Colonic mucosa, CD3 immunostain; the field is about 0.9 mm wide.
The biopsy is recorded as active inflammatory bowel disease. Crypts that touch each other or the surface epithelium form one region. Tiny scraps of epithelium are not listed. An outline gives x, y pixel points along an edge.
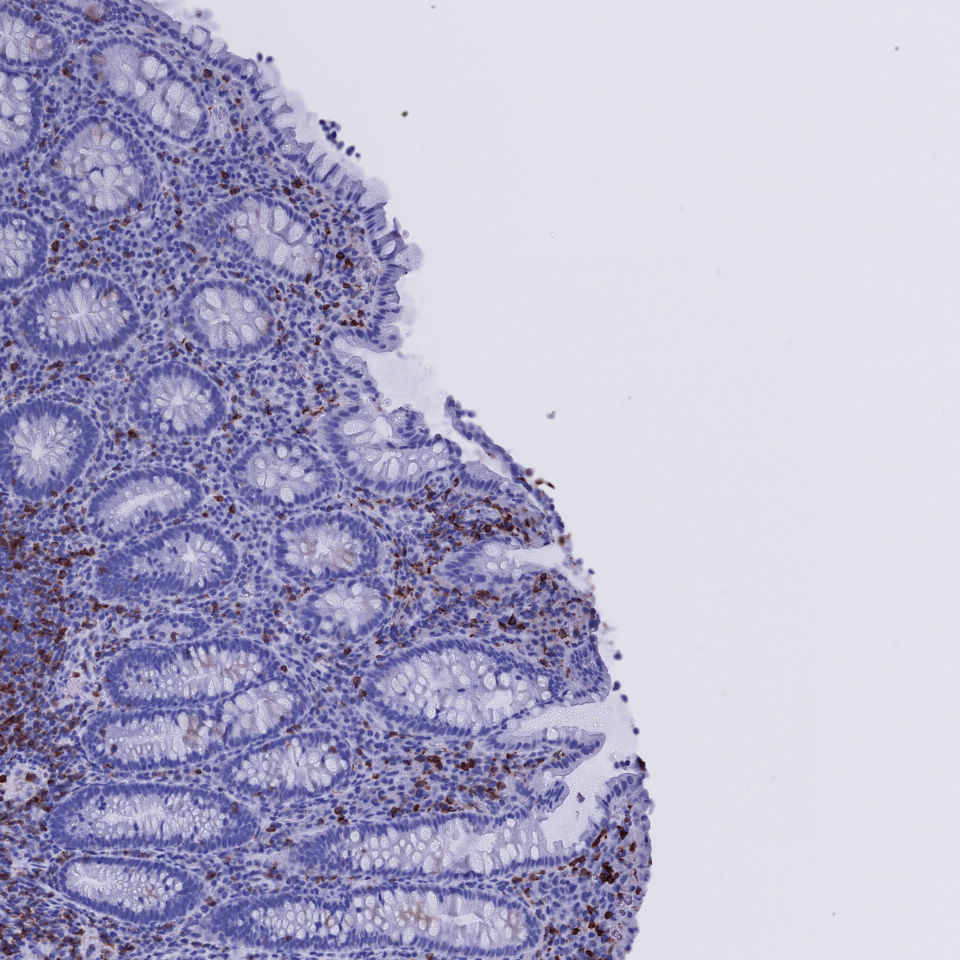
Epithelium:
0,3 0,61 18,68 0,66 0,169 33,148 41,130 42,90 23,71 49,68 70,57 71,51 55,26 19,7
37,0 97,26 134,23 138,14 145,16 171,40 241,81 278,152 316,185 360,213 380,264 373,313 365,326 336,329 323,343 333,367 357,381 364,396 337,411 321,427 325,445 346,474 361,486 385,494 408,493 450,479 466,490 525,504 529,499 523,485 526,468 474,421 478,415 475,409 464,407 450,393 441,401 454,430 477,448 475,458 466,459 456,443 430,431 421,413 407,406 387,410 381,404 366,357 386,355 400,346 400,324 407,309 406,295 399,291 399,285 417,263 401,225 387,216 385,189 333,156 310,133 310,115 302,114 300,102 288,94 279,72 271,65 235,54 193,18 163,11 151,0
43,166 62,205 90,221 138,210 156,198 160,187 156,164 146,148 107,117 79,119 61,135
85,54 95,83 179,144 193,144 207,133 210,115 201,94 158,51 129,36 112,36
19,213 0,213 0,294 36,275 48,254 43,225
190,227 191,238 204,249 230,250 298,286 318,279 328,264 328,251 313,225 285,202 261,193 217,203
130,296 100,275 69,275 33,291 19,327 28,345 49,359 110,352 139,327
136,383 130,411 133,420 148,434 171,439 202,437 220,424 226,411 219,389 199,371 182,363 153,367
178,307 177,321 187,335 222,360 255,356 276,336 276,317 256,291 239,282 210,279 200,283
76,407 37,399 0,417 0,477 20,497 55,496 78,480 88,465 99,432
203,489 193,476 171,468 134,470 111,481 91,500 87,525 103,542 118,542 193,512 203,499
228,474 245,501 269,509 308,505 336,487 334,470 314,449 271,435 248,448
308,698 273,652 246,639 137,649 104,677 111,699 129,711 96,717 84,742 112,769 171,769 275,736 301,718
238,552 222,532 205,523 181,525 103,559 96,569 95,586 109,601 204,595 231,581
593,647 578,649 564,670 450,638 382,659 365,676 360,693 385,719 415,733 479,740 507,754 562,751 521,775 516,789 524,803 500,816 460,812 332,827 291,851 291,861 308,870 376,877 382,883 337,900 296,892 242,899 216,911 205,930 222,943 263,950 399,948 496,959 532,949 541,925 523,905 491,893 408,881 485,881 577,863 605,836 622,800 649,798 640,775 614,776 595,794 594,809 573,842 550,841 544,829 571,797 568,778 603,749 607,736 577,725 530,724 553,710 603,703 612,679
283,525 273,541 273,563 297,582 317,585 302,605 303,628 331,641 354,642 370,634 390,608 390,590 377,573 382,547 374,533 343,514 310,515
552,540 533,529 511,535 485,535 443,559 435,568 435,575 443,587 463,591 545,587 546,582 541,579 543,570 520,559 518,553 549,548
352,753 328,731 294,733 240,753 223,767 220,777 232,789 257,799 315,798 351,776
50,826 53,838 70,849 210,852 248,842 258,825 247,809 207,789 130,783 79,791 57,807
57,874 69,899 134,924 171,921 211,904 196,877 150,859 84,855 67,859
Epithelium makes up about 50% of the tissue, in 20 regions, 5 cut by the border.